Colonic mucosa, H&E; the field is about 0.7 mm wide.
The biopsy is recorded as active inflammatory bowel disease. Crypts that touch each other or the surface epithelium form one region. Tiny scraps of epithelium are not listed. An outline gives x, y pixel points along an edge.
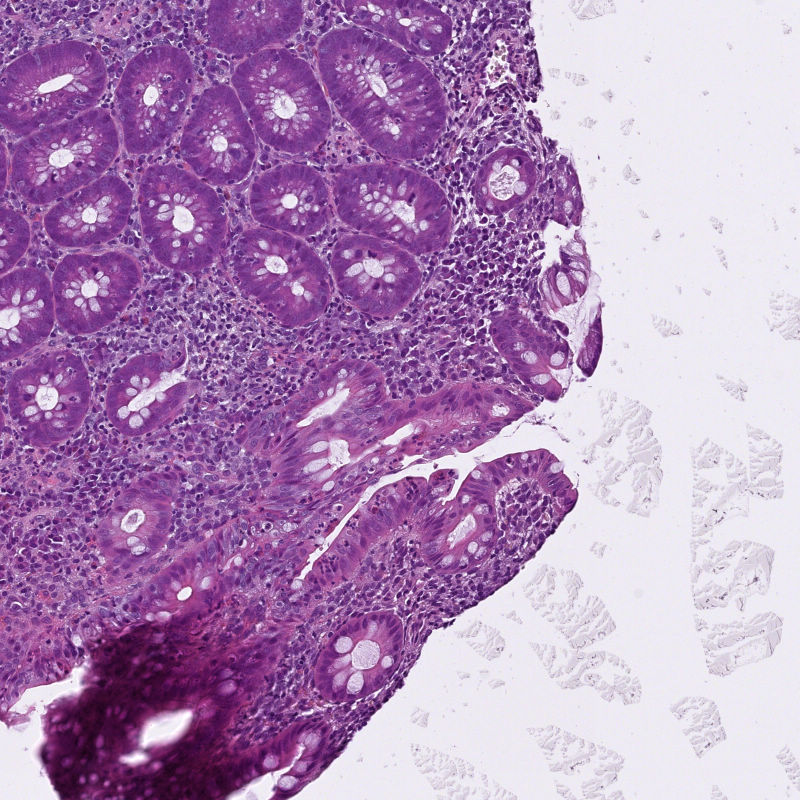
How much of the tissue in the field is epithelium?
About 55%.
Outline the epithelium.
(64, 41) (39, 47) (7, 69) (0, 122) (22, 136) (12, 156) (16, 189) (33, 204) (56, 203) (45, 217) (54, 243) (86, 248) (124, 228) (133, 195) (119, 178) (100, 177) (120, 147) (110, 115) (93, 108) (106, 85) (103, 59) (85, 43)
(169, 46) (138, 54) (128, 64) (115, 95) (124, 142) (136, 153) (158, 149) (172, 138) (195, 87) (191, 61)
(302, 0) (211, 0) (212, 42) (229, 54) (251, 54) (233, 76) (235, 89) (207, 89) (183, 131) (184, 160) (216, 184) (249, 172) (257, 150) (253, 127) (265, 142) (292, 153) (318, 145) (331, 127) (328, 102) (309, 66) (282, 49) (261, 50) (297, 31)
(346, 0) (346, 14) (370, 33) (337, 29) (320, 43) (317, 62) (329, 96) (381, 153) (404, 160) (427, 154) (445, 128) (448, 107) (436, 77) (417, 58) (447, 47) (451, 19) (421, 0)
(136, 262) (118, 251) (99, 256) (74, 254) (62, 260) (52, 280) (30, 268) (0, 279) (0, 313) (9, 310) (9, 319) (14, 312) (18, 314) (14, 325) (0, 326) (0, 363) (40, 344) (56, 321) (77, 334) (89, 334) (111, 323) (140, 282)
(11, 209) (0, 211) (0, 274) (11, 269) (23, 256) (30, 240) (25, 220)
(156, 165) (139, 185) (140, 218) (149, 247) (161, 263) (175, 270) (195, 272) (208, 267) (225, 245) (227, 219) (219, 196) (174, 164)
(291, 164) (253, 185) (250, 207) (262, 227) (244, 234) (233, 267) (241, 290) (283, 323) (297, 326) (325, 310) (331, 289) (323, 262) (293, 236) (310, 235) (326, 223) (331, 197) (318, 173)
(366, 164) (346, 169) (334, 185) (340, 218) (365, 234) (341, 240) (331, 266) (345, 296) (360, 310) (384, 317) (401, 310) (420, 287) (414, 256) (445, 246) (452, 214) (442, 189) (426, 176)
(517, 147) (501, 147) (483, 162) (472, 185) (477, 206) (488, 215) (500, 216) (520, 206) (535, 189) (537, 171) (526, 152)
(578, 234) (562, 247) (559, 260) (539, 280) (539, 298) (549, 311) (573, 304) (589, 286) (591, 261) (586, 242)
(573, 167) (564, 170) (559, 178) (557, 198) (552, 212) (553, 220) (563, 226) (578, 225) (583, 220) (585, 209) (579, 176)
(528, 403) (499, 383) (394, 400) (374, 366) (345, 359) (285, 407) (252, 413) (238, 435) (274, 462) (264, 506) (190, 547) (149, 584) (73, 620) (51, 642) (20, 654) (0, 646) (0, 720) (8, 727) (28, 720) (11, 709) (23, 692) (64, 680) (88, 654) (87, 686) (40, 716) (38, 760) (61, 799) (228, 799) (286, 767) (270, 799) (295, 796) (336, 758) (330, 726) (309, 717) (239, 750) (229, 744) (229, 724) (327, 591) (402, 524) (413, 525) (436, 573) (476, 571) (497, 546) (496, 496) (512, 480) (534, 479) (560, 519) (579, 494) (550, 451) (513, 452) (480, 463) (448, 500) (457, 479) (451, 469) (377, 489) (311, 562) (318, 538) (399, 466) (402, 448) (383, 442) (412, 427) (417, 454) (435, 460) (493, 439); excluding (193, 714) (191, 729) (181, 742) (166, 742) (154, 746) (146, 765) (134, 768) (120, 758) (133, 754) (140, 746) (139, 727) (144, 718) (173, 709) (189, 711); excluding (270, 599) (264, 617) (243, 644) (213, 651) (206, 644) (193, 641) (193, 631) (227, 595) (260, 589); excluding (343, 440) (347, 443) (347, 450) (351, 461) (347, 464) (341, 465) (334, 470) (330, 462) (330, 456) (332, 452) (330, 447) (330, 442); excluding (349, 391) (349, 394) (346, 399) (334, 413) (327, 414) (321, 417) (315, 417) (312, 422) (308, 425) (304, 426) (299, 425) (299, 423) (307, 418) (315, 408) (319, 407) (322, 404) (334, 397) (339, 391) (347, 389)
(67, 351) (41, 356) (18, 370) (8, 384) (11, 415) (26, 441) (37, 447) (67, 439) (90, 404) (86, 368)
(183, 347) (170, 353) (140, 355) (116, 373) (106, 397) (106, 410) (121, 433) (130, 437) (140, 436) (177, 414) (191, 389) (191, 385) (183, 380) (157, 392) (149, 403) (135, 410) (128, 407) (138, 395) (157, 388) (181, 370) (188, 355)
(513, 297) (492, 321) (493, 341) (531, 390) (550, 401) (557, 400) (564, 392) (560, 370) (570, 371) (575, 364) (585, 375) (595, 371) (603, 349) (601, 318) (595, 318) (582, 345) (573, 350) (566, 341) (541, 332) (522, 311) (520, 301)
(173, 473) (157, 472) (142, 478) (103, 517) (98, 527) (98, 541) (105, 570) (111, 577) (121, 578) (137, 568) (165, 543) (172, 497) (179, 482)
(396, 616) (388, 611) (361, 615) (334, 634) (316, 667) (316, 686) (323, 699) (353, 702) (387, 683) (401, 664) (406, 640)